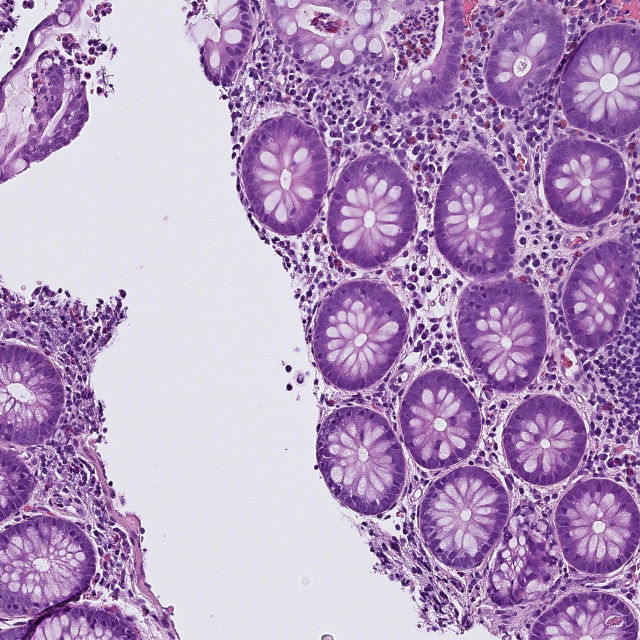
Colon biopsy, H&E, 10×.
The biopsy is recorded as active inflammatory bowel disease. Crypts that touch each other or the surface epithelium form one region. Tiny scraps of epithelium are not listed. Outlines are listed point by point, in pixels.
Epithelium:
(86, 0) (59, 0) (55, 11) (30, 33) (21, 56) (0, 83) (0, 185) (68, 144) (79, 134) (89, 117) (86, 83) (80, 70) (68, 67) (62, 60) (57, 62) (51, 59) (45, 70) (45, 110) (37, 110) (33, 114) (33, 122) (24, 135) (11, 133) (8, 125) (2, 123) (8, 87) (43, 48) (53, 31) (73, 22)
(247, 0) (235, 0) (218, 14) (219, 37) (208, 38) (200, 49) (203, 72) (217, 86) (233, 80) (250, 47) (254, 19)
(280, 116) (253, 133) (244, 153) (242, 178) (258, 220) (291, 236) (307, 230) (316, 219) (328, 186) (329, 163) (314, 129)
(265, 0) (274, 32) (306, 74) (327, 80) (371, 69) (395, 112) (430, 110) (433, 121) (442, 119) (461, 67) (466, 0); excluding (441, 3) (444, 23) (441, 46) (436, 56) (421, 70) (401, 75) (396, 59) (381, 35) (387, 12) (402, 12)
(544, 4) (532, 4) (517, 11) (499, 31) (487, 59) (485, 79) (488, 89) (506, 106) (520, 105) (533, 96) (552, 73) (564, 50) (566, 31) (562, 20)
(611, 24) (589, 33) (570, 53) (559, 95) (572, 124) (620, 138) (639, 128) (639, 30)
(381, 154) (361, 157) (344, 169) (328, 211) (333, 247) (363, 269) (382, 266) (397, 256) (418, 222) (416, 198) (406, 174)
(470, 149) (457, 155) (444, 174) (436, 195) (433, 235) (438, 250) (453, 268) (485, 280) (505, 274) (515, 262) (516, 203) (492, 162)
(562, 140) (552, 148) (546, 163) (546, 199) (563, 221) (580, 228) (593, 226) (621, 201) (626, 169) (620, 155) (606, 145) (579, 138)
(632, 237) (596, 246) (578, 262) (563, 295) (566, 319) (576, 342) (585, 348) (603, 346) (621, 325) (634, 283)
(3, 345) (0, 347) (0, 441) (21, 446) (40, 444) (54, 434) (64, 409) (61, 375) (33, 348)
(376, 281) (345, 283) (318, 313) (314, 357) (324, 378) (342, 390) (373, 386) (397, 361) (406, 342) (409, 321) (401, 302)
(444, 370) (433, 370) (419, 377) (411, 385) (399, 412) (408, 450) (417, 463) (431, 470) (443, 469) (467, 458) (476, 448) (482, 433) (482, 418) (475, 398) (459, 378)
(525, 278) (467, 288) (458, 304) (458, 334) (469, 364) (490, 388) (505, 394) (530, 385) (548, 346) (544, 302)
(0, 449) (1, 523) (27, 504) (35, 486) (25, 463) (12, 452)
(337, 410) (323, 423) (316, 461) (340, 503) (369, 517) (387, 511) (397, 501) (406, 481) (407, 462) (387, 420) (365, 407)
(448, 473) (429, 488) (420, 505) (419, 529) (426, 546) (440, 562) (456, 570) (477, 567) (495, 552) (487, 588) (492, 602) (503, 608) (529, 602) (535, 595) (532, 585) (542, 583) (546, 576) (546, 546) (519, 532) (500, 542) (511, 505) (504, 487) (490, 473) (478, 467)
(553, 395) (538, 395) (523, 403) (503, 431) (508, 464) (522, 479) (540, 487) (567, 478) (587, 447) (581, 416)
(592, 479) (580, 482) (561, 499) (555, 523) (567, 561) (581, 571) (604, 576) (632, 558) (639, 545) (639, 511) (620, 485)
(0, 534) (0, 613) (31, 618) (1, 631) (0, 639) (142, 639) (134, 619) (115, 606) (73, 605) (90, 588) (98, 561) (74, 523) (41, 515)
(639, 625) (631, 609) (615, 595) (577, 592) (542, 615) (529, 639) (638, 639)
Epithelium makes up about 55% of the tissue, in 21 regions, 9 cut by the border.